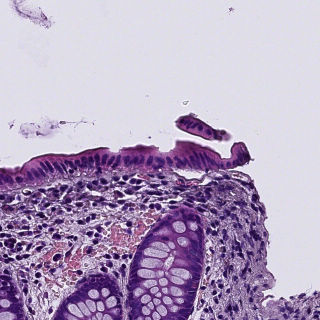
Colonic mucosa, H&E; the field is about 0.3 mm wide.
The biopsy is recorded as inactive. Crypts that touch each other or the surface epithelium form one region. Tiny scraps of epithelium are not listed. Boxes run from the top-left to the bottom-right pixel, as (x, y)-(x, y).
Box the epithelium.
(177, 115)-(225, 142)
(0, 141)-(250, 191)
(53, 207)-(206, 319)
(0, 273)-(26, 319)
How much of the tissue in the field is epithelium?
About 35%.